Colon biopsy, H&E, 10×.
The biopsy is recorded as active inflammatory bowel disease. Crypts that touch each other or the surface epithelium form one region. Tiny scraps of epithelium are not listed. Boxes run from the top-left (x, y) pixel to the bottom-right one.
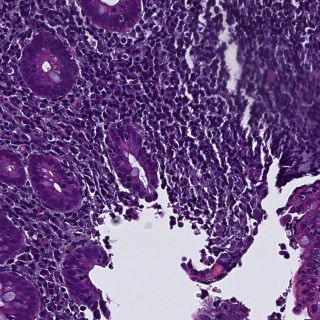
Epithelium makes up about 20% of the tissue, in 9 regions, 6 cut by the border.
Epithelium:
(20, 34) to (78, 97)
(78, 0) to (141, 32)
(107, 125) to (159, 200)
(0, 213) to (24, 264)
(0, 149) to (82, 211)
(63, 244) to (110, 307)
(279, 180) to (319, 319)
(0, 272) to (40, 319)
(194, 298) to (249, 319)